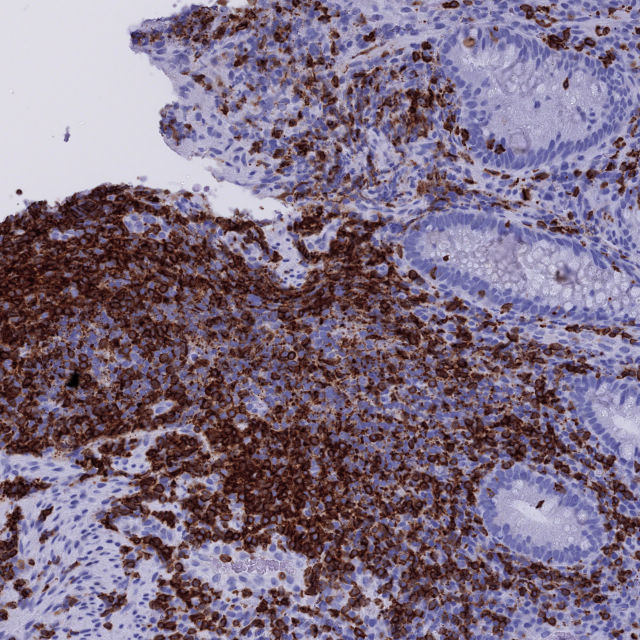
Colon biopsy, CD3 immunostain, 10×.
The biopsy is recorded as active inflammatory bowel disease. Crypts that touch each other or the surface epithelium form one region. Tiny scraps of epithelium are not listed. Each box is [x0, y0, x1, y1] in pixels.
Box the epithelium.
[337, 0, 426, 9]
[439, 26, 635, 171]
[402, 210, 639, 332]
[614, 181, 639, 259]
[571, 373, 639, 473]
[480, 467, 604, 564]
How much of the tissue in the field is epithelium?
About 15%.